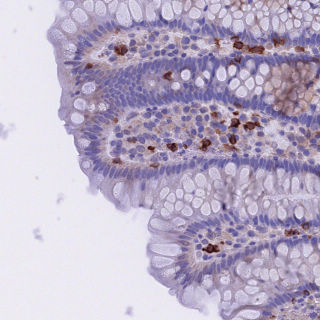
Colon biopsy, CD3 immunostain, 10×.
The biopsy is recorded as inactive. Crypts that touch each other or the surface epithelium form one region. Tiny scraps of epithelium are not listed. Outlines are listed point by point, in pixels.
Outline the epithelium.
(57, 0) (61, 12) (47, 40) (61, 89) (58, 114) (91, 191) (119, 211) (150, 213) (149, 274) (183, 307) (216, 298) (221, 319) (278, 319) (319, 294) (319, 162) (232, 154) (138, 164) (109, 154) (112, 131) (129, 114) (214, 104) (319, 131) (319, 56) (208, 53) (125, 65) (96, 57) (112, 39) (154, 31) (214, 44) (317, 48) (319, 0); excluding (196, 258) (196, 246) (203, 236) (227, 228) (257, 231) (300, 229) (305, 232) (302, 236) (273, 237) (211, 262) (199, 262)
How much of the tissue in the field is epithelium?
About 75%.